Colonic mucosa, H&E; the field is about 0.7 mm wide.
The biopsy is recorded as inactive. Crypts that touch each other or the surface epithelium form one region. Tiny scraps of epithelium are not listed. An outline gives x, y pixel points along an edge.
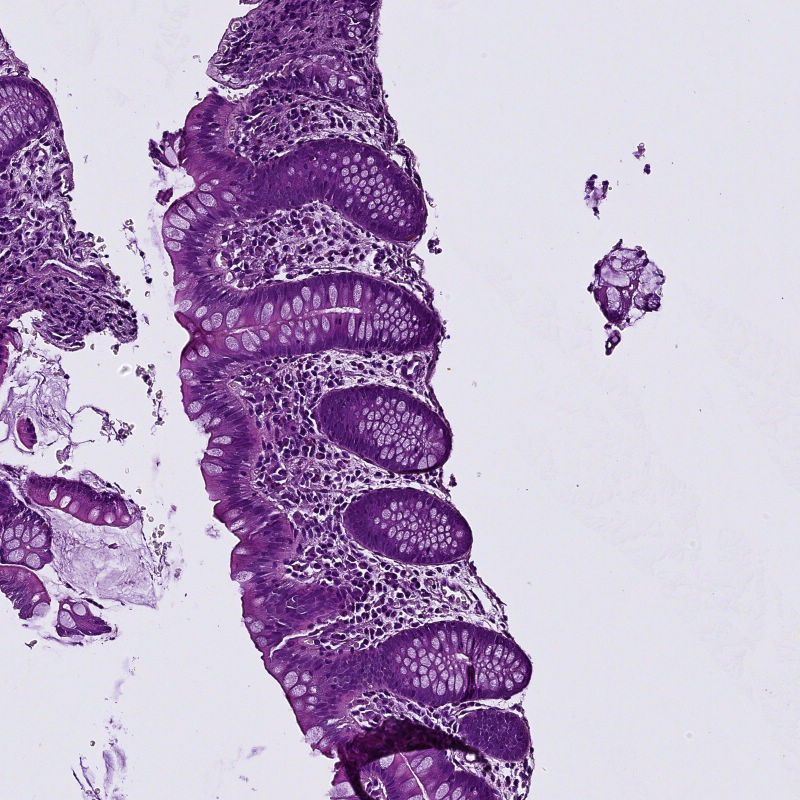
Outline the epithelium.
22,76 0,77 0,179 12,158 57,116 50,93
214,92 161,143 194,183 165,211 161,233 173,267 176,318 189,336 180,356 182,403 208,436 201,472 214,515 238,540 230,573 241,590 243,621 314,749 335,760 332,799 501,799 486,781 455,767 434,731 396,721 362,732 352,725 349,706 363,692 378,690 435,707 506,700 528,686 530,659 509,638 460,620 407,629 370,649 314,653 309,625 336,614 348,593 301,585 284,575 294,542 291,526 253,486 261,442 230,387 239,366 329,350 420,352 436,341 441,324 414,294 358,272 236,289 218,265 224,227 321,202 383,239 404,243 425,229 423,197 382,151 347,138 315,140 266,164 234,154 228,136 234,108
374,96 363,75 357,73 344,55 336,50 321,61 290,63 271,80 272,85 279,89 322,94 352,106 371,101
380,0 342,0 337,9 337,27 345,41 354,43 366,34 377,14
620,245 595,266 593,287 601,311 616,325 624,321 634,305 656,310 663,285 659,269 649,258
8,324 0,326 0,389 7,375 11,353 18,347 20,335 17,329
0,477 0,589 22,617 41,618 51,598 38,572 53,559 54,532 40,515 16,502
22,417 18,423 18,435 24,446 32,448 36,443 36,432 32,422 26,417
27,481 27,491 35,502 84,523 124,529 134,522 126,501 118,494 61,476 33,474
320,403 318,423 324,433 344,449 388,471 429,475 441,469 451,455 454,440 448,424 398,387 370,384 339,389
344,515 345,527 363,547 414,566 452,563 470,551 474,540 463,516 426,490 375,490 352,503
59,604 55,628 61,636 65,638 92,637 108,630 105,621 92,610 88,603 82,600 66,599
461,721 460,730 476,752 506,762 517,761 528,752 529,731 511,712 480,709
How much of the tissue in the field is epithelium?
About 50%.